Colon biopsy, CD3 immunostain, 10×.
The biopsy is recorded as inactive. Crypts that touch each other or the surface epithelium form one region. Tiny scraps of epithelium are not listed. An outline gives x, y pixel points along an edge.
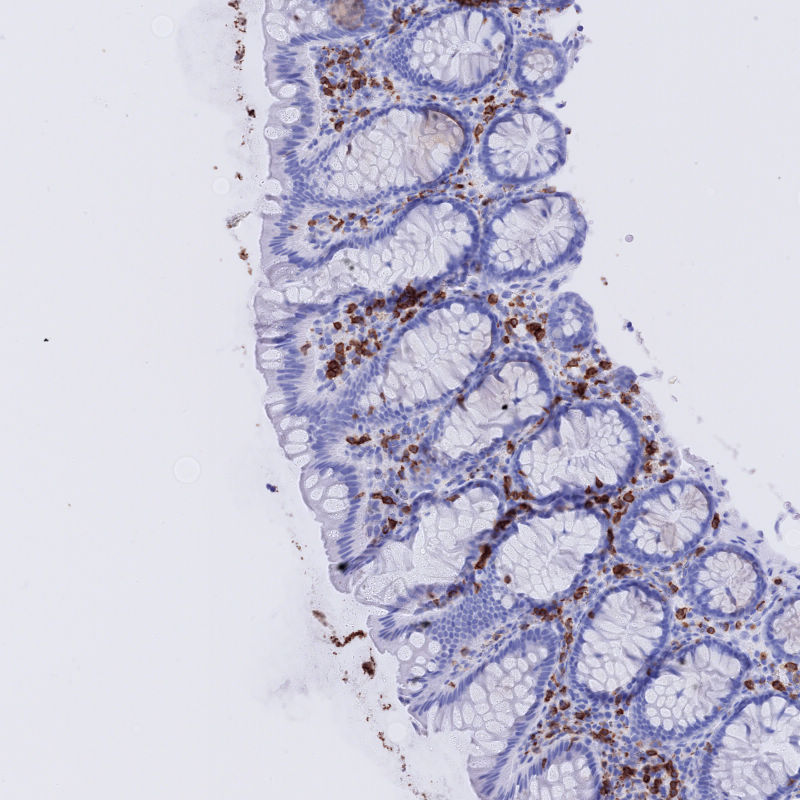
Epithelium:
264,0 265,79 277,99 268,176 281,192 265,196 278,211 261,216 255,358 277,396 265,412 280,446 308,456 299,489 321,524 329,579 381,610 353,634 397,660 397,694 419,730 430,721 435,733 470,732 466,770 479,799 603,799 596,755 573,739 511,773 556,662 553,631 526,630 440,685 486,632 556,610 611,536 595,500 640,472 638,423 611,401 559,405 532,353 496,355 500,321 475,297 429,302 331,396 308,392 313,318 352,300 395,310 460,273 503,283 551,274 583,247 585,216 548,186 483,227 454,198 417,197 375,231 305,250 310,213 434,188 466,157 471,129 444,106 395,103 311,152 318,101 307,48 377,31 383,13 372,0; excluding 492,543 491,552 484,570 477,582 471,587 466,595 443,607 418,614 413,612 413,609 418,604 438,596 448,585 462,581 467,577 485,545 490,542; excluding 533,428 514,453 511,476 520,495 535,507 516,516 499,534 506,497 490,481 476,480 448,493 421,495 412,503 409,515 393,531 375,540 366,538 363,531 364,482 359,468 343,450 355,432 396,425 409,417 438,409 437,417 418,446 416,463 419,469 430,475 447,478 478,464 526,428
511,0 459,0 440,8 397,41 384,64 421,90 455,97 483,90 505,70 512,48 503,18 486,5
553,114 540,107 516,107 496,119 482,139 479,160 485,174 506,186 542,182 557,174 567,160 567,136
549,35 530,37 517,48 514,79 529,93 556,89 569,71 567,56
566,292 553,301 545,313 545,334 557,348 565,352 581,352 591,347 593,310 578,294
709,489 695,478 675,478 642,493 619,524 615,539 620,552 650,565 672,564 695,553 716,515
603,592 578,628 570,684 599,704 629,703 636,733 652,745 682,743 727,713 701,757 695,799 789,793 799,765 761,745 771,737 799,754 799,700 771,690 733,707 751,669 746,654 711,637 669,652 672,613 661,593 637,581
719,543 688,568 684,590 689,603 704,616 739,619 760,606 767,590 766,575 752,553 734,544
799,591 768,616 763,630 773,654 790,663 799,663
Epithelium makes up about 70% of the tissue, in 9 regions, 4 cut by the border.